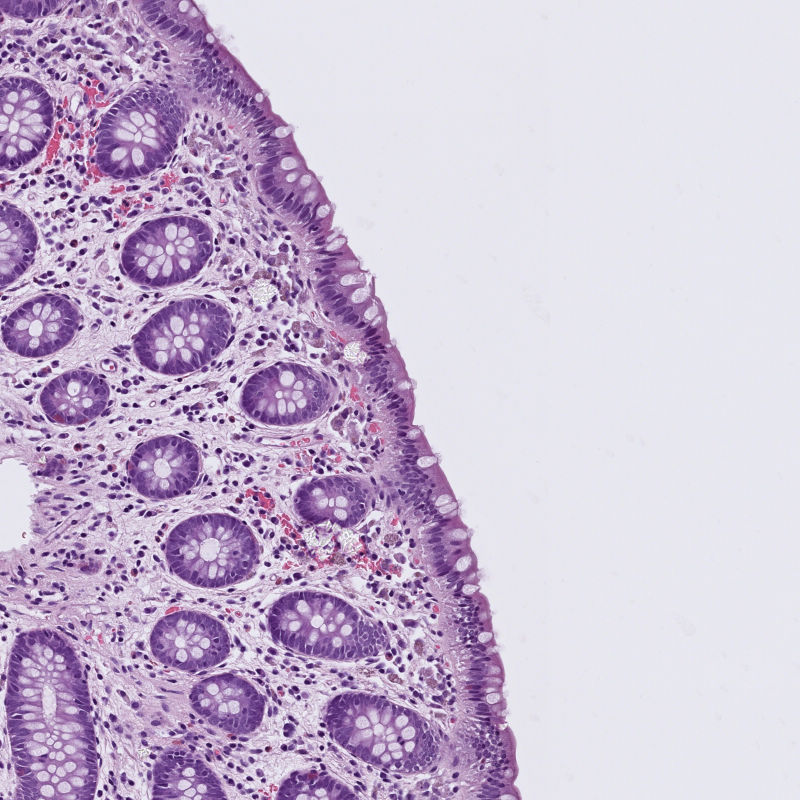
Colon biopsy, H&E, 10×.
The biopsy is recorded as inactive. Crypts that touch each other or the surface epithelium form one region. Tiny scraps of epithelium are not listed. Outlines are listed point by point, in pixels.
Epithelium:
(23, 76) (0, 79) (0, 169) (12, 171) (32, 162) (53, 132) (52, 98) (42, 84)
(0, 9) (17, 19) (35, 20) (49, 16) (67, 0) (0, 0)
(131, 0) (143, 23) (176, 55) (177, 76) (170, 85) (138, 86) (102, 117) (97, 172) (122, 182) (155, 171) (175, 150) (195, 110) (218, 115) (248, 142) (259, 191) (306, 246) (315, 296) (340, 338) (362, 355) (350, 376) (378, 409) (388, 449) (376, 478) (314, 479) (298, 490) (294, 507) (312, 526) (347, 529) (372, 511) (407, 521) (420, 532) (425, 563) (443, 599) (439, 633) (454, 654) (461, 706) (456, 723) (444, 729) (383, 695) (346, 692) (327, 705) (328, 729) (350, 754) (389, 772) (419, 775) (437, 763) (460, 774) (461, 799) (522, 799) (506, 720) (505, 668) (490, 604) (481, 591) (478, 559) (460, 504) (414, 423) (415, 387) (390, 336) (385, 307) (347, 238) (333, 225) (335, 208) (291, 127) (222, 43) (194, 0)
(7, 202) (0, 203) (0, 289) (30, 269) (39, 246) (33, 223) (24, 212)
(212, 231) (189, 216) (172, 215) (149, 221) (127, 239) (122, 251) (125, 273) (132, 281) (154, 289) (192, 279) (213, 252)
(78, 309) (53, 293) (35, 297) (6, 318) (2, 339) (7, 348) (28, 359) (47, 357) (63, 349) (74, 338) (80, 324)
(90, 370) (73, 369) (65, 372) (44, 388) (39, 403) (50, 419) (62, 425) (78, 426) (92, 421) (103, 412) (110, 389) (104, 380)
(229, 311) (204, 297) (172, 302) (152, 316) (135, 336) (134, 352) (142, 365) (155, 373) (180, 376) (194, 372) (218, 357) (229, 344) (233, 327)
(246, 383) (240, 406) (267, 426) (307, 425) (328, 409) (336, 394) (328, 376) (294, 362) (264, 368)
(176, 435) (163, 435) (140, 444) (127, 465) (134, 488) (156, 502) (182, 496) (198, 480) (202, 461) (196, 447)
(27, 631) (11, 650) (4, 698) (12, 799) (94, 799) (100, 754) (87, 676) (65, 637)
(150, 634) (153, 655) (164, 665) (184, 672) (220, 664) (229, 656) (232, 645) (225, 626) (192, 609) (178, 609) (164, 616)
(166, 541) (171, 572) (209, 590) (249, 579) (261, 559) (251, 529) (225, 513) (195, 515) (180, 523)
(267, 616) (267, 628) (275, 641) (330, 662) (376, 657) (392, 639) (382, 623) (365, 618) (341, 598) (315, 590) (282, 597)
(155, 764) (151, 799) (229, 799) (214, 771) (184, 746) (169, 747)
(198, 682) (191, 690) (190, 701) (206, 722) (236, 736) (250, 734) (260, 726) (266, 701) (249, 681) (226, 672)
(276, 799) (360, 799) (338, 779) (316, 770) (293, 772) (283, 781)
Epithelium makes up about 45% of the tissue, in 17 regions, 7 cut by the border.